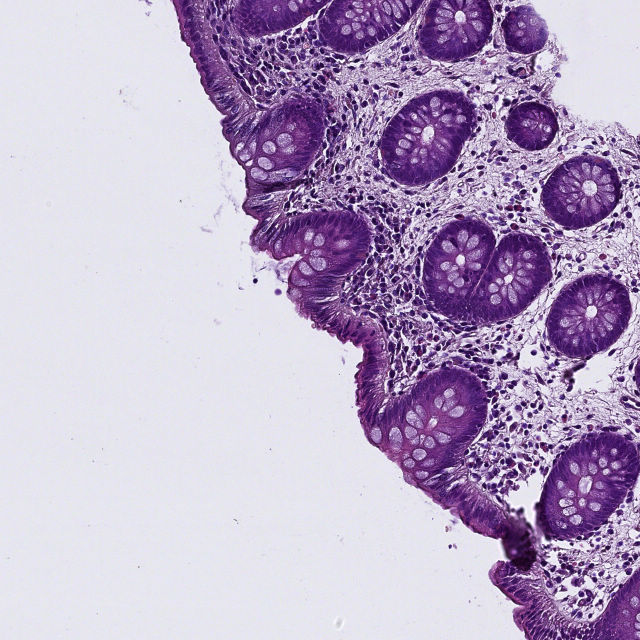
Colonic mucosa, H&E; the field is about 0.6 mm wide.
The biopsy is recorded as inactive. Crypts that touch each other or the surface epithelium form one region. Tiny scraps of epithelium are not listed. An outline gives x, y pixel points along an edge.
Epithelium:
(170, 0) (202, 86) (222, 116) (231, 155) (244, 171) (243, 209) (256, 221) (251, 243) (275, 259) (292, 261) (287, 292) (300, 314) (362, 350) (356, 403) (367, 441) (409, 483) (468, 528) (500, 542) (504, 558) (491, 578) (515, 605) (513, 619) (526, 639) (639, 639) (639, 569) (598, 619) (577, 625) (556, 609) (533, 578) (538, 554) (530, 533) (469, 478) (466, 450) (489, 408) (474, 376) (442, 369) (400, 396) (386, 391) (388, 364) (378, 331) (337, 299) (342, 280) (367, 254) (372, 239) (367, 222) (341, 211) (289, 218) (276, 198) (310, 166) (325, 134) (321, 107) (298, 97) (261, 114) (222, 63) (204, 20) (203, 0)
(234, 23) (246, 37) (266, 36) (300, 24) (330, 3) (320, 33) (334, 50) (361, 55) (396, 35) (425, 0) (239, 0)
(463, 93) (434, 90) (421, 94) (391, 120) (380, 148) (387, 170) (395, 179) (418, 187) (453, 168) (477, 122) (475, 108)
(433, 0) (420, 30) (425, 54) (454, 63) (481, 51) (490, 39) (494, 22) (488, 0)
(522, 5) (515, 7) (506, 16) (502, 32) (511, 49) (528, 55) (546, 45) (549, 32) (543, 18) (533, 8)
(526, 102) (511, 111) (506, 121) (506, 131) (511, 140) (529, 152) (540, 151) (555, 139) (559, 131) (558, 119) (546, 105)
(444, 228) (426, 253) (422, 280) (433, 306) (451, 319) (478, 326) (506, 321) (526, 310) (552, 277) (548, 251) (532, 235) (498, 241) (471, 217)
(605, 159) (575, 156) (554, 170) (541, 193) (543, 207) (552, 220) (572, 230) (584, 229) (613, 212) (621, 201) (623, 186) (616, 169)
(607, 274) (581, 276) (551, 305) (546, 320) (548, 339) (568, 357) (586, 358) (606, 351) (628, 328) (633, 313) (629, 293)
(632, 443) (618, 434) (591, 433) (568, 448) (554, 465) (536, 506) (536, 521) (542, 531) (564, 540) (606, 523) (639, 477) (639, 453)
Epithelium makes up about 50% of the tissue, in 10 regions, 4 cut by the border.